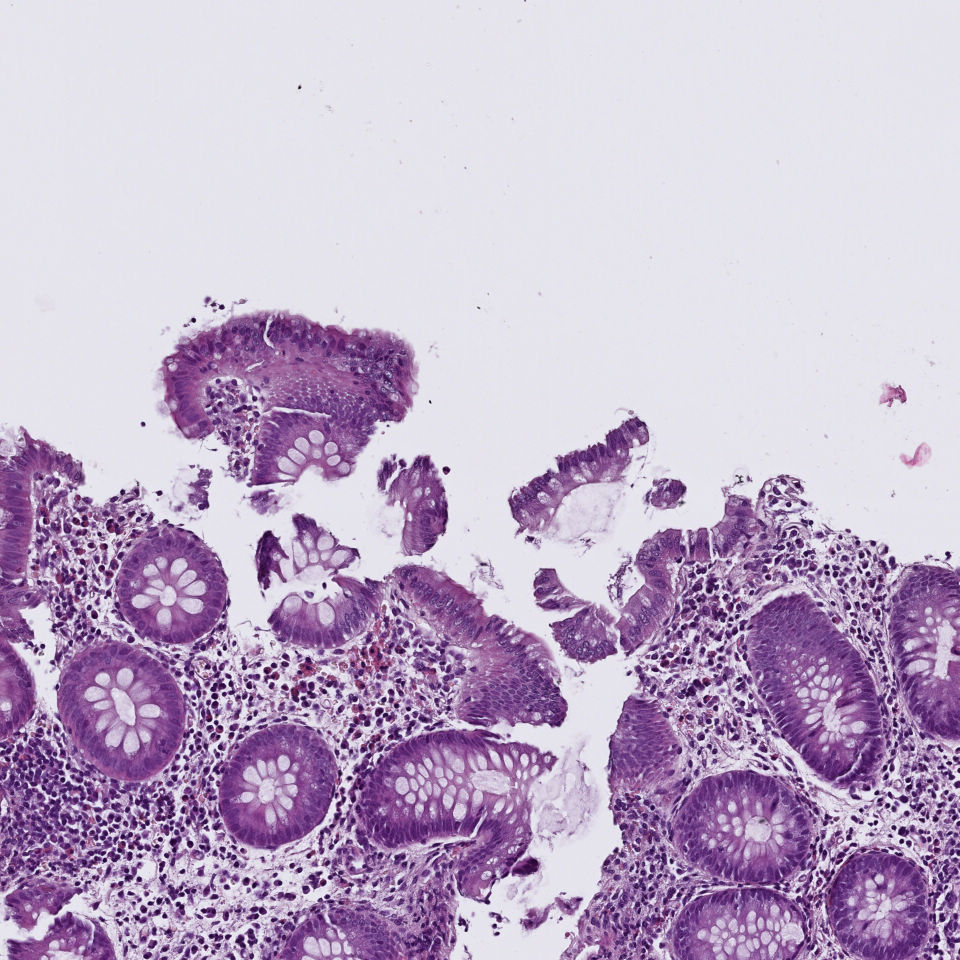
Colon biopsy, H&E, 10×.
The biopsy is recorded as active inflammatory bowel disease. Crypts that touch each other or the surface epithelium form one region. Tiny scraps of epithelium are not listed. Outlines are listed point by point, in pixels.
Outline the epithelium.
403,341 380,331 288,320 286,312 240,316 179,344 163,361 164,400 183,436 200,440 212,431 202,405 208,380 236,376 258,383 269,402 255,441 252,481 265,489 250,497 250,506 260,515 275,514 281,497 272,485 294,482 310,468 329,480 349,476 376,423 405,415 415,366
29,436 14,444 11,455 0,450 0,441 0,740 29,720 37,701 34,677 14,649 18,643 30,647 35,637 21,611 42,602 28,583 33,479 58,474 79,485 85,481 79,462
206,468 201,468 197,475 197,479 189,484 193,491 188,496 189,502 203,511 208,509 210,506 207,488 210,485 212,472
386,461 378,485 387,490 391,504 398,502 404,509 404,550 409,556 422,556 444,530 449,515 445,488 426,457 419,457 410,466
645,423 638,418 624,421 603,441 560,457 555,470 550,468 537,477 511,502 514,519 530,531 543,531 551,525 564,499 574,490 605,479 619,482 631,463 630,451 649,441 650,434
751,501 734,495 728,499 724,516 715,526 686,531 667,529 647,540 636,558 643,583 620,610 618,618 576,596 554,568 541,568 533,581 535,599 549,611 581,608 553,625 556,641 568,656 582,662 601,660 619,650 634,651 658,629 671,608 675,594 674,564 725,557 753,537 758,518
645,494 649,504 656,508 667,510 681,506 684,503 684,495 687,488 677,479 664,478 655,480 653,484 656,489 654,491 650,490
170,532 135,546 122,565 117,593 124,613 141,636 182,645 217,622 228,580 202,541
299,515 290,552 269,532 261,540 261,583 269,587 274,576 284,581 284,563 290,562 297,576 309,568 329,572 340,591 319,602 287,596 269,617 281,641 325,650 346,644 400,590 469,653 470,674 457,713 470,728 427,733 395,748 375,770 357,814 369,836 391,850 474,836 476,846 457,868 457,888 468,899 487,900 495,884 509,875 530,875 538,865 526,856 533,838 531,788 558,759 552,751 507,741 494,728 555,728 564,721 568,705 553,679 552,654 542,639 488,614 476,595 423,565 397,567 382,581 339,576 356,561 357,550
781,595 750,622 758,691 784,739 838,789 866,789 885,757 868,667 809,596
917,565 892,598 890,644 902,697 922,729 958,741 959,572
90,648 64,672 57,695 60,715 82,752 107,774 149,779 181,743 186,717 181,692 160,664 139,649 119,642
306,728 280,724 254,734 223,771 221,814 243,843 272,850 307,836 325,818 338,767 328,745
644,690 624,703 609,742 609,780 637,792 667,791 682,749 666,713
6,899 7,917 28,933 37,926 42,913 54,917 40,939 29,936 13,940 8,959 58,959 57,953 71,954 76,959 117,959 112,942 99,924 90,924 70,913 58,916 76,894 73,889 34,883
704,779 682,804 671,835 693,866 751,887 693,901 673,925 674,953 798,959 811,936 808,917 785,895 756,885 781,882 805,866 814,832 786,784 752,770
853,857 840,868 827,894 828,920 837,941 867,959 915,956 930,930 920,871 895,855
280,957 397,959 401,948 386,922 356,909 338,908 307,920 289,939
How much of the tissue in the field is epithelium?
About 45%.